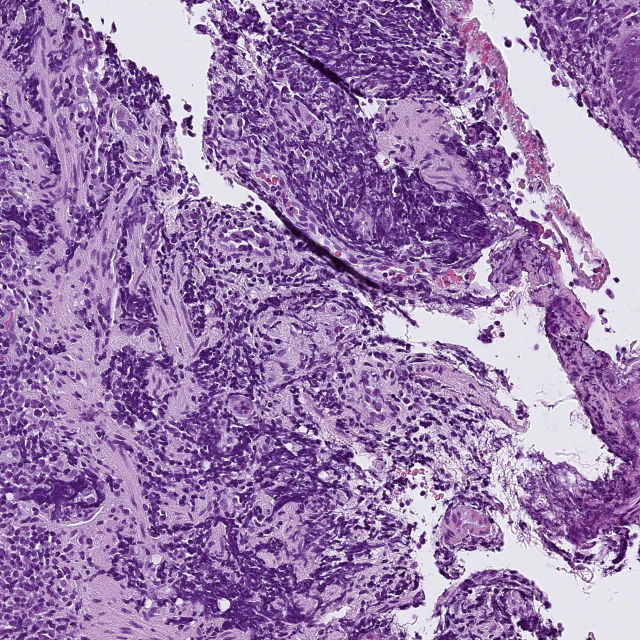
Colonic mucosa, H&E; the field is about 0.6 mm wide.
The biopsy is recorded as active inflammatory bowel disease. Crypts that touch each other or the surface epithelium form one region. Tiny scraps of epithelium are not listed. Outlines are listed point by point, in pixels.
Epithelium makes up under 5% of the tissue, in 1 region, 1 cut by the border.
Epithelium:
(639, 29) (623, 39) (609, 61) (620, 106) (639, 134)